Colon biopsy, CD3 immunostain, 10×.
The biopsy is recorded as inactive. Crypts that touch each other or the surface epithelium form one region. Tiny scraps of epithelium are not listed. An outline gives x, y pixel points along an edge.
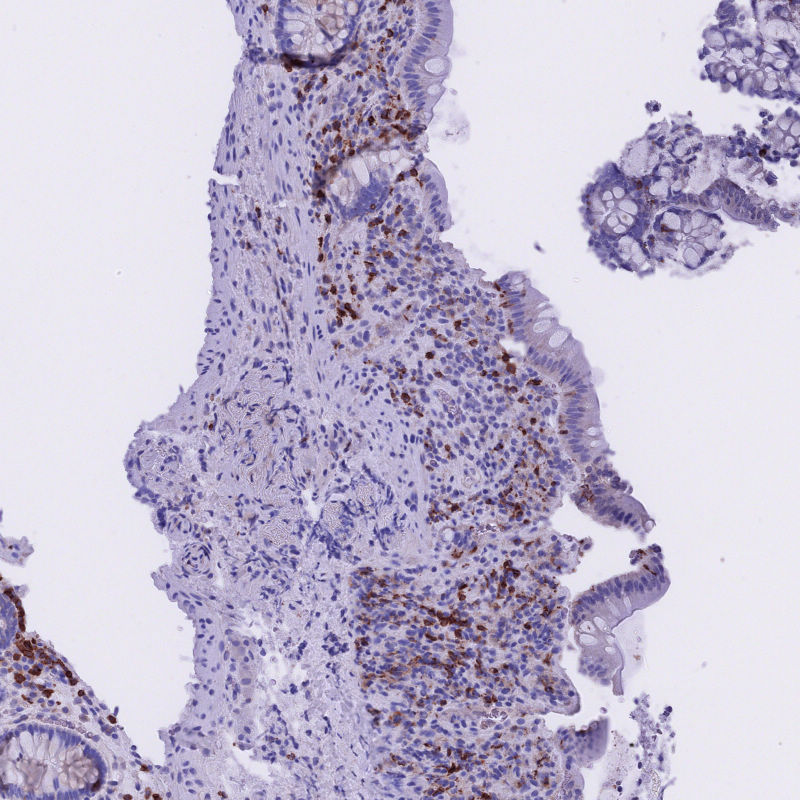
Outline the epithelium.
283,61 305,70 337,64 351,49 368,0 279,0 274,34
419,0 419,26 397,73 408,103 407,124 348,149 322,172 320,182 346,222 377,211 395,185 412,182 441,235 454,220 447,207 445,179 425,154 427,130 452,68 454,10 451,0
799,112 789,107 758,129 761,148 729,136 719,154 723,164 732,166 731,174 700,190 691,186 692,165 674,157 659,157 640,174 613,161 606,164 581,199 595,256 640,279 672,262 699,272 721,251 727,219 759,231 776,232 781,222 797,228 799,198 782,203 754,187 778,184 765,165 769,155 799,159
721,0 716,22 702,33 704,78 726,93 735,90 750,98 799,105 799,0 764,8 754,2 749,9 737,0
509,270 491,284 506,315 507,333 514,344 522,345 523,361 558,388 559,437 569,459 585,475 568,498 597,524 630,531 644,542 655,521 628,492 610,460 613,450 605,437 597,384 584,346 560,323 550,300 528,274
0,591 0,654 13,644 21,624 13,601
658,545 649,549 649,558 639,570 594,585 573,602 570,611 573,638 579,649 578,669 616,693 624,690 624,654 617,628 636,611 661,599 671,584 663,550
0,732 0,798 86,799 105,786 105,758 82,735 39,722
605,720 598,719 579,729 562,728 552,736 551,744 561,756 563,799 585,799 582,770 605,754 609,744 609,726
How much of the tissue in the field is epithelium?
About 20%.